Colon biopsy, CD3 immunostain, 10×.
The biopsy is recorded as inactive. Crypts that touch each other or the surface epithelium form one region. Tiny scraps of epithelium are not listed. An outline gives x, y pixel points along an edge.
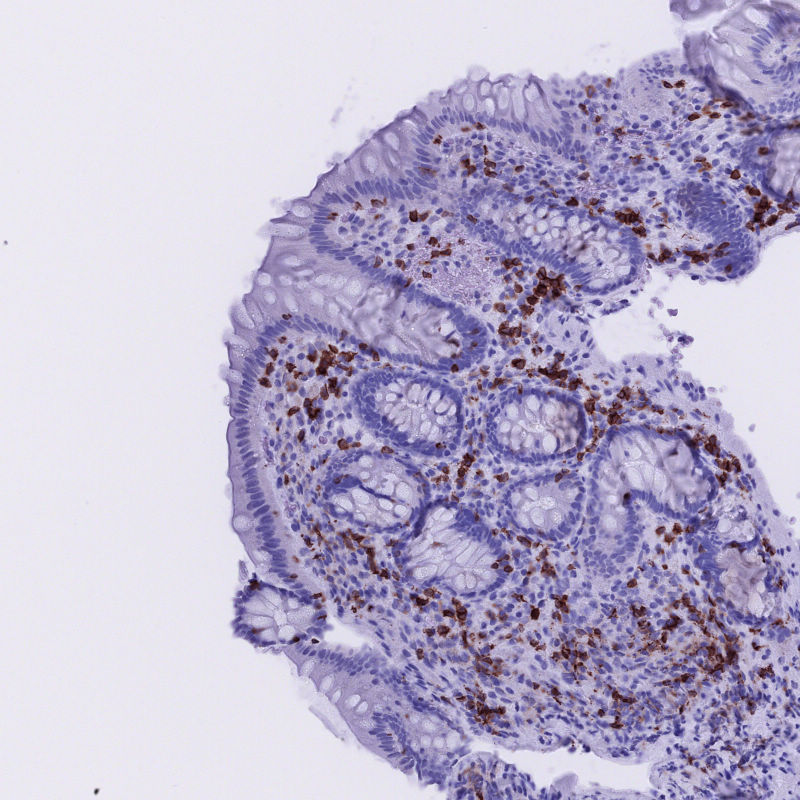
Epithelium makes up about 45% of the tissue, in 9 regions, 2 cut by the border.
Epithelium:
(530, 76) (469, 77) (399, 117) (349, 158) (332, 159) (312, 193) (289, 204) (273, 222) (267, 257) (250, 293) (234, 307) (227, 336) (224, 438) (232, 525) (256, 568) (235, 602) (234, 630) (257, 646) (284, 653) (372, 752) (439, 787) (467, 748) (464, 729) (422, 698) (379, 653) (322, 641) (329, 626) (323, 597) (298, 562) (265, 475) (259, 403) (277, 350) (296, 335) (324, 336) (373, 357) (441, 372) (463, 370) (482, 356) (487, 331) (478, 319) (347, 246) (335, 223) (344, 211) (368, 204) (435, 201) (439, 145) (463, 128) (492, 127) (564, 160) (590, 158) (585, 129)
(623, 77) (629, 94) (644, 102) (662, 101) (674, 79) (688, 76) (740, 101) (748, 92) (755, 116) (798, 111) (799, 56) (774, 61) (771, 54) (780, 43) (799, 39) (799, 0) (674, 0) (685, 18) (723, 9) (729, 14) (712, 35) (690, 37) (681, 50) (645, 55) (630, 63)
(769, 126) (739, 148) (740, 160) (773, 198) (799, 204) (799, 124)
(452, 197) (448, 220) (459, 231) (547, 264) (585, 293) (612, 292) (639, 273) (641, 244) (609, 220) (496, 184)
(685, 181) (676, 190) (676, 200) (688, 224) (711, 241) (715, 266) (731, 276) (746, 275) (755, 266) (756, 248) (740, 212) (709, 186)
(353, 387) (352, 406) (376, 435) (420, 455) (456, 452) (465, 414) (456, 390) (403, 370) (378, 370)
(330, 461) (323, 503) (333, 519) (377, 532) (411, 528) (394, 549) (409, 581) (474, 601) (504, 583) (509, 558) (476, 511) (433, 499) (417, 468) (372, 448)
(486, 415) (492, 445) (512, 462) (544, 463) (568, 456) (589, 435) (587, 411) (573, 397) (553, 390) (516, 389)
(504, 495) (504, 517) (543, 539) (567, 536) (587, 508) (584, 562) (602, 577) (620, 573) (632, 559) (644, 508) (678, 519) (699, 575) (736, 620) (763, 625) (780, 611) (781, 580) (756, 518) (716, 481) (683, 431) (646, 424) (613, 430) (591, 468) (588, 502) (573, 472) (523, 476)